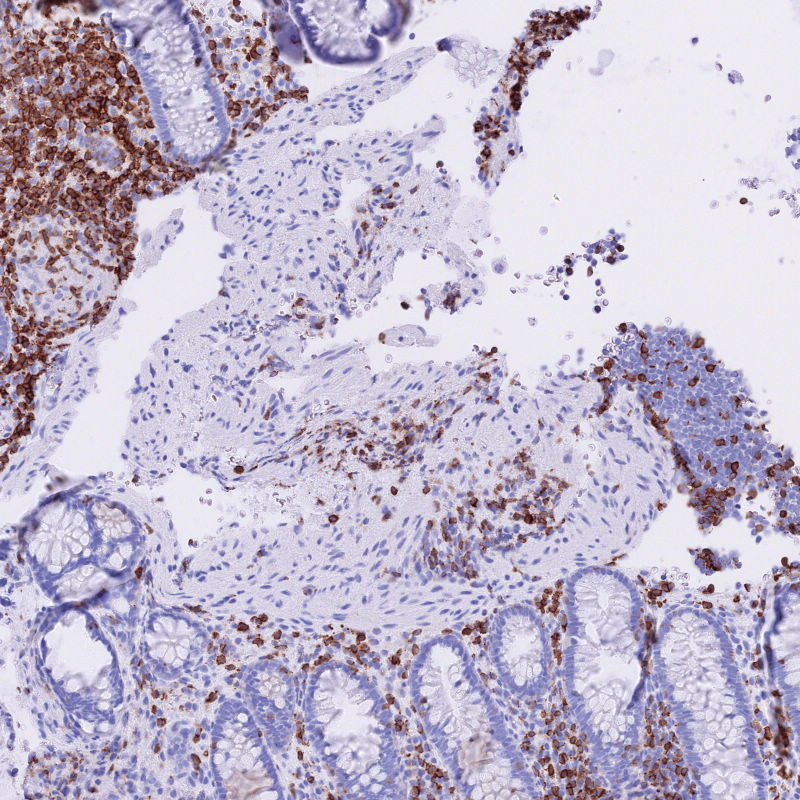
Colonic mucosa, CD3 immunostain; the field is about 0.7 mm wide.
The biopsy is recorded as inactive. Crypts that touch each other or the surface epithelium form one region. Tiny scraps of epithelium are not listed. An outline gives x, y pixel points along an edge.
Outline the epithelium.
13,0 0,0 0,67 17,59 22,52
98,0 117,13 112,22 145,87 166,151 189,167 204,169 228,148 231,126 215,70 183,0
269,16 277,50 289,60 314,56 333,65 367,65 379,58 381,37 398,36 403,0 384,0 387,15 376,23 360,17 368,0 289,0 294,21 282,9
0,301 0,360 1,360 6,354 9,347 11,327 9,318
60,492 23,519 16,538 40,588 56,604 37,630 41,667 70,720 92,737 105,737 125,703 121,665 109,637 128,656 137,653 143,588 133,572 142,558 142,524 106,494; excluding 57,623 69,627 76,617 83,616 89,637 100,642 109,653 110,663 103,666 90,683 80,672 56,677 53,665 46,663 52,649 45,637
167,607 153,612 146,622 141,647 154,670 166,679 173,679 193,666 210,639 200,622
423,643 409,671 411,703 463,799 543,799 464,643 450,633; excluding 437,645 443,648 449,648 450,651 458,658 458,660 451,664 446,671 448,680 451,683 452,690 451,696 457,702 461,703 458,707 460,716 458,718 454,716 453,710 447,701 444,687 440,677 441,673 440,667 432,666 433,662 431,657 432,650
512,603 500,609 493,620 488,636 488,652 498,677 510,691 521,697 542,696 551,684 553,647 550,633 532,604; excluding 504,658 504,655 509,650 506,645 513,642 514,636 511,634 512,632 535,634 535,639 531,643 534,644 537,641 539,643 538,647 532,648 528,653 521,654 517,660 513,658 509,662
573,572 563,598 567,707 601,773 617,786 634,776 651,672 699,799 769,799 751,697 721,621 683,606 668,612 649,639 637,581 607,564; excluding 697,682 711,682 715,683 716,682 715,678 712,676 709,676 707,673 710,671 717,672 724,679 724,681 722,685 723,686 721,688 717,688 716,691 719,692 723,698 731,699 732,702 731,703 723,702 719,699 716,701 718,707 714,708 709,704 712,700 710,695 714,691 711,688 702,689 700,687 696,686 695,685; excluding 576,681 581,680 585,682 592,673 598,673 600,670 598,664 591,662 599,655 599,650 602,646 612,655 628,655 631,659 635,659 640,668 639,680 632,689 629,686 630,682 628,680 624,681 620,678 613,678 600,687 591,682 579,692 576,689; excluding 601,586 606,591 609,591 611,593 611,595 609,597 609,605 605,611 602,610 599,614 596,612 591,613 587,617 589,619 591,619 594,624 597,625 596,631 597,635 599,637 598,639 599,641 596,643 592,641 590,637 587,635 585,631 586,623 583,620 585,617 581,616 580,613 586,607 595,607 597,609 601,608 598,602 598,594 597,593 598,588
784,586 774,599 773,619 764,636 764,652 768,673 778,687 796,738 799,765 799,680 794,683 788,680 790,674 799,672 799,667 789,668 790,660 799,658 799,582
277,658 247,669 244,690 250,708 230,699 216,714 209,758 218,799 288,799 273,758 284,755 292,742 297,684
320,662 309,679 303,726 342,798 407,799 393,712 377,684 352,664; excluding 338,688 345,692 349,699 358,696 359,698 353,701 356,704 367,700 372,702 369,709 363,714 375,719 377,725 373,726 370,724 367,728 365,737 355,734 349,734 345,737 339,735 326,735 325,732 327,727 342,713 340,708 335,708 332,704 332,696 336,693
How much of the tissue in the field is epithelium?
About 20%.